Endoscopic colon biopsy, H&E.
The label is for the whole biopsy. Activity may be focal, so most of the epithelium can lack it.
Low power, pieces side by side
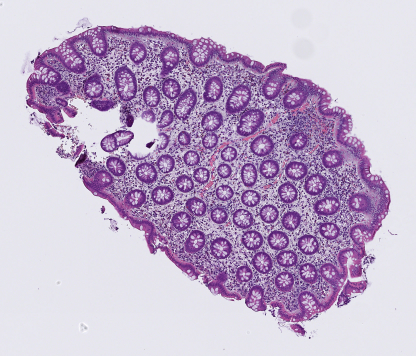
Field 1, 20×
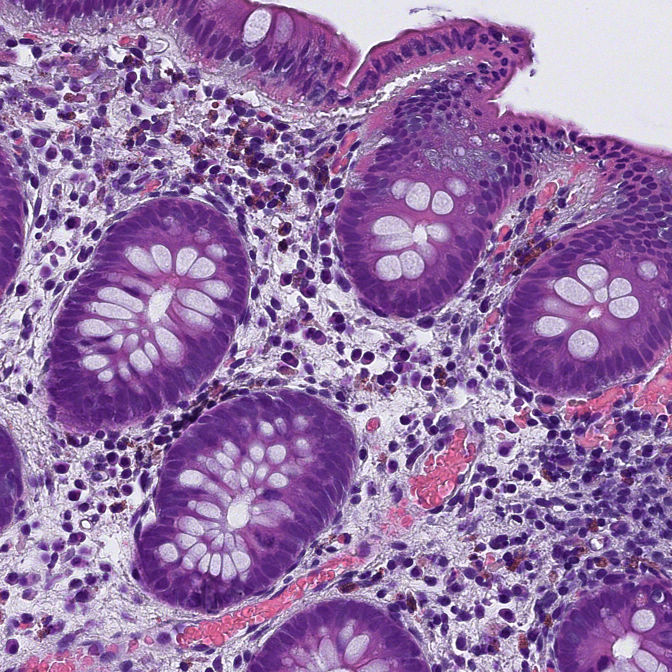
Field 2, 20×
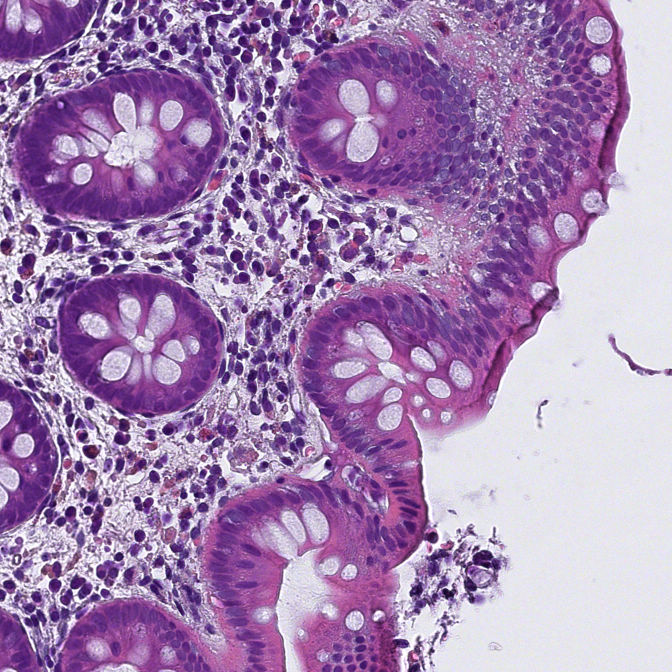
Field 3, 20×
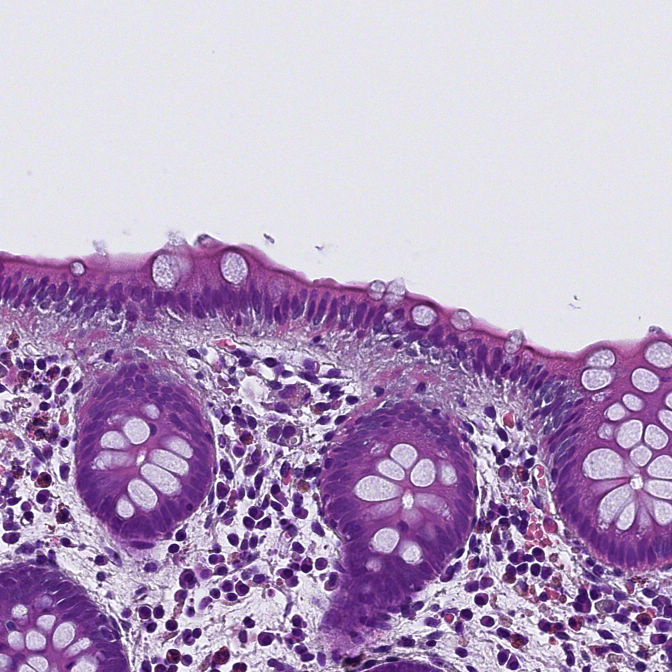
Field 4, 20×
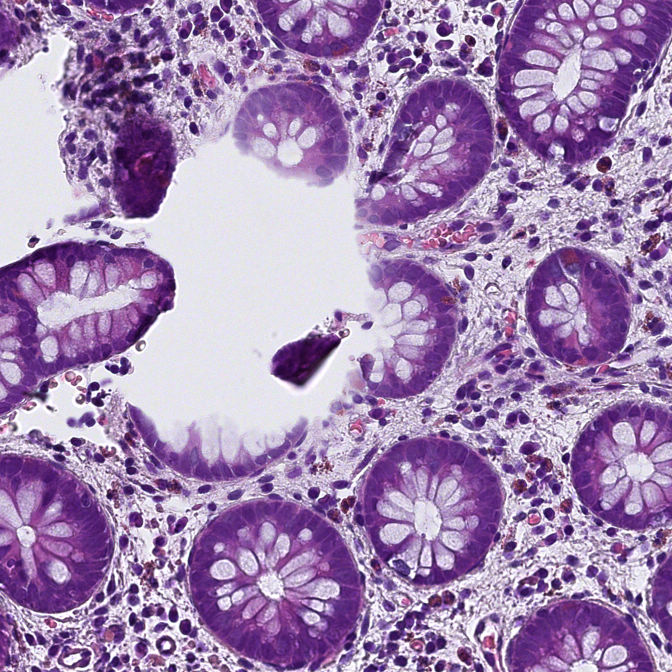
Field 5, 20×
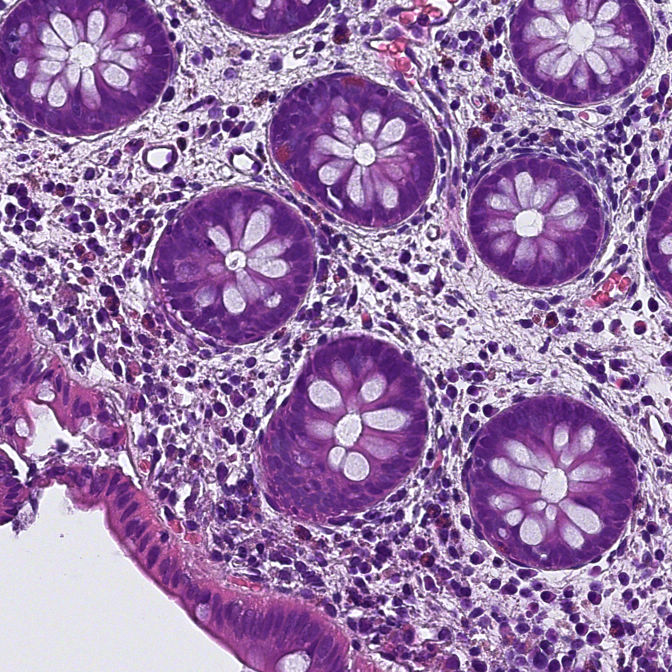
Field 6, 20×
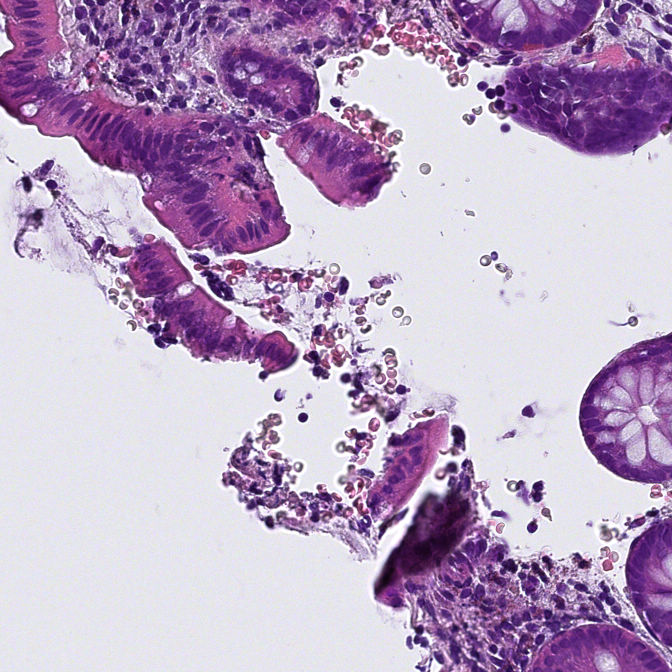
No active colitis: no neutrophils within the epithelium.